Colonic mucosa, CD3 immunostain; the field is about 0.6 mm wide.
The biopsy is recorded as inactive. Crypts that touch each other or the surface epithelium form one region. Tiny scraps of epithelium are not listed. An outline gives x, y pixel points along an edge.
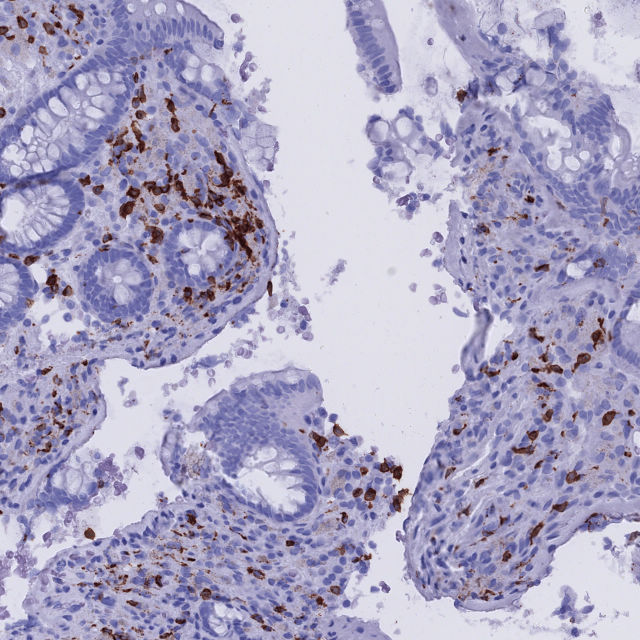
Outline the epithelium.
197,5 94,0 110,19 106,42 55,86 28,97 0,130 0,339 27,318 38,291 21,259 57,247 77,227 86,194 70,173 99,159 114,140 143,64 162,59 178,83 218,108 241,160 262,172 278,163 275,128 235,94 219,61 227,50 225,31; excluding 17,200 24,206 22,215 16,224 16,229 8,231 1,226 1,221 7,211 8,201
345,0 345,22 360,61 359,70 369,78 376,95 394,98 404,89 401,50 385,3
407,105 393,117 373,114 364,128 373,148 368,169 374,187 391,200 401,199 400,185 409,180 418,163 429,160 436,164 444,154 442,145 426,132 425,119
434,0 441,26 476,73 481,91 514,98 509,131 551,195 551,223 581,226 595,240 558,271 559,286 625,286 609,347 616,366 639,381 639,320 631,315 639,307 639,153 613,97 570,64 573,41 565,34 564,12 552,9 535,19 548,57 533,58 509,27 484,31 462,0
96,250 76,270 82,302 107,323 133,320 146,313 156,291 155,276 145,257 123,247
229,229 205,219 186,219 174,225 161,249 167,285 172,289 197,289 222,279 238,257 238,244
319,376 289,363 240,377 206,401 187,424 179,409 163,408 159,416 169,426 157,459 164,474 174,474 186,435 201,433 222,473 223,492 235,505 275,525 304,520 317,506 320,480 297,423 302,413 324,403; excluding 240,479 255,469 258,469 271,477 275,477 280,485 287,490 288,495 276,507 273,505 273,500 268,495 264,494 259,489 254,492 245,485 241,484
98,449 82,452 74,444 46,473 21,506 25,535 30,534 41,518 55,520 88,509 98,491 108,486 106,477 95,468 103,456
201,604 198,610 201,629 210,638 246,639 255,631 247,613 229,595 214,594
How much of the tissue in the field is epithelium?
About 30%.